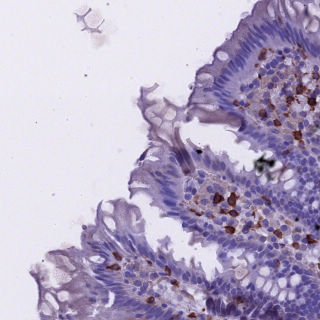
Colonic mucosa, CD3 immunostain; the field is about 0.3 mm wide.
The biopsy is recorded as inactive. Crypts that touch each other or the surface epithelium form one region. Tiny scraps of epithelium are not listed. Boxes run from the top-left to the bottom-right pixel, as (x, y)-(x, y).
Epithelium:
(35, 0)-(319, 319)
Epithelium makes up about 65% of the tissue, in 1 region, 1 cut by the border.